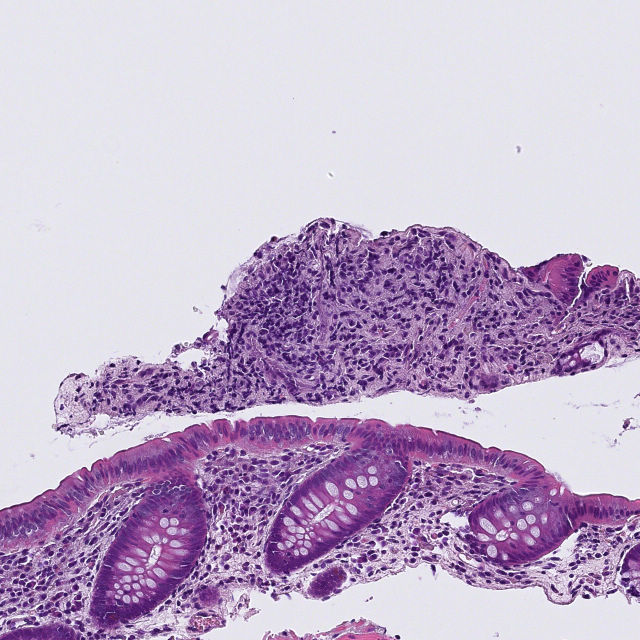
Colonic mucosa, H&E; the field is about 0.6 mm wide.
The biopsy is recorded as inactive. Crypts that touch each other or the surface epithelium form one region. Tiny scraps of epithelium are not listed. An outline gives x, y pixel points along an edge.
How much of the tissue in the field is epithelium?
About 30%.
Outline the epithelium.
523,270 526,277 544,286 564,305 571,304 578,296 587,300 601,290 613,289 621,276 616,267 604,265 596,267 583,280 585,267 577,254 562,254
0,551 45,540 106,488 143,479 143,498 109,548 92,595 92,618 108,630 149,615 196,566 208,532 196,466 226,445 256,453 310,443 348,447 294,491 273,523 264,559 277,575 317,560 380,518 404,489 415,461 482,467 514,481 481,503 463,530 470,553 502,568 543,557 585,524 619,526 639,519 639,498 575,494 523,453 425,427 349,417 221,418 100,459 33,500 1,510
69,627 52,623 41,627 20,628 6,633 0,639 77,639
346,575 339,568 333,568 325,574 317,576 310,586 310,591 318,598 325,598 338,590 347,579
639,543 626,555 621,566 622,584 628,593 639,599